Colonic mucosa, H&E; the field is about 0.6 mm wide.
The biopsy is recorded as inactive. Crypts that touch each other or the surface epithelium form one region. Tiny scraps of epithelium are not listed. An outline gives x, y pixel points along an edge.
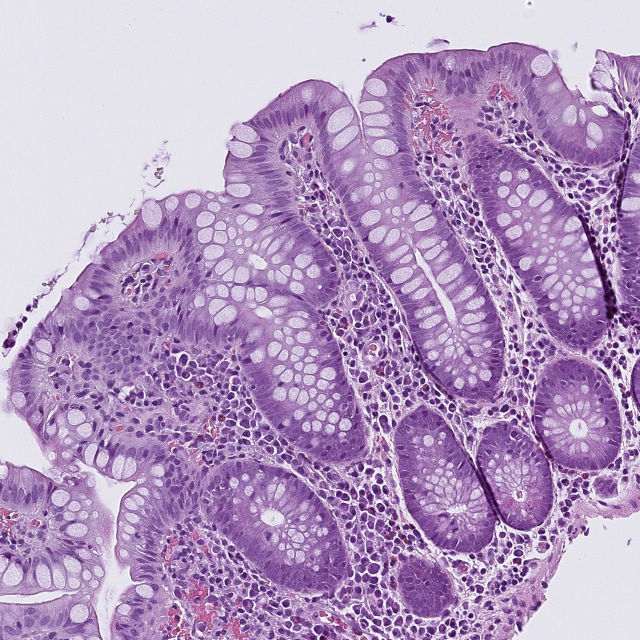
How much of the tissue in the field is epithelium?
About 60%.
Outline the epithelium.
(639, 55) (595, 50) (589, 85) (608, 93) (612, 105) (571, 90) (556, 65) (539, 74) (534, 62) (544, 50) (517, 42) (394, 57) (366, 79) (355, 106) (329, 83) (304, 81) (248, 122) (255, 135) (246, 144) (250, 153) (228, 152) (221, 193) (189, 190) (158, 200) (155, 224) (140, 213) (94, 256) (7, 372) (11, 404) (50, 466) (42, 472) (0, 460) (0, 505) (40, 510) (54, 534) (50, 546) (31, 556) (0, 545) (0, 596) (63, 595) (0, 602) (0, 639) (43, 630) (59, 632) (57, 639) (102, 639) (96, 599) (113, 536) (115, 559) (129, 569) (132, 583) (114, 609) (110, 639) (142, 639) (146, 618) (163, 596) (163, 540) (198, 504) (279, 586) (308, 595) (334, 591) (350, 559) (337, 523) (306, 483) (251, 460) (210, 471) (152, 440) (108, 439) (92, 408) (54, 398) (50, 362) (71, 351) (109, 381) (126, 383) (140, 374) (149, 342) (159, 334) (236, 347) (256, 403) (294, 445) (335, 465) (365, 452) (364, 415) (324, 315) (340, 286) (339, 268) (299, 215) (278, 160) (279, 141) (307, 129) (316, 136) (312, 143) (331, 187) (405, 312) (423, 371) (455, 397) (491, 400) (506, 365) (503, 324) (418, 173) (411, 101) (429, 95) (466, 107) (488, 84) (505, 81) (551, 148) (598, 167) (618, 156) (628, 129) (623, 112) (628, 103) (639, 104); excluding (81, 463) (95, 469) (100, 474) (110, 479) (122, 483) (134, 483) (134, 485) (121, 498) (118, 514) (116, 516) (114, 516) (100, 503) (95, 488) (90, 484) (90, 473) (81, 469); excluding (172, 255) (177, 262) (179, 279) (152, 303) (148, 317) (136, 320) (120, 306) (121, 275) (134, 262) (153, 252); excluding (417, 251) (420, 253) (425, 263) (429, 267) (430, 273) (438, 284) (439, 287) (451, 302) (455, 312) (455, 320) (453, 322) (451, 322) (448, 319) (444, 307) (438, 297) (437, 292) (433, 287) (432, 283) (424, 270) (418, 264) (415, 254)
(470, 131) (466, 169) (485, 223) (539, 315) (567, 347) (597, 345) (616, 304) (587, 218) (530, 161) (485, 132)
(639, 128) (636, 144) (618, 181) (616, 209) (620, 248) (618, 287) (625, 308) (639, 320)
(594, 366) (560, 359) (540, 377) (532, 421) (543, 450) (513, 424) (500, 421) (484, 431) (474, 460) (435, 411) (420, 407) (401, 421) (394, 435) (399, 482) (408, 511) (440, 549) (469, 554) (492, 540) (498, 522) (529, 531) (544, 522) (554, 504) (549, 458) (570, 469) (597, 471) (617, 457) (622, 416) (612, 388)
(412, 557) (398, 572) (400, 594) (414, 613) (425, 618) (438, 616) (453, 603) (454, 585) (437, 564)